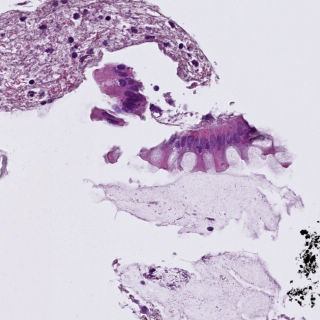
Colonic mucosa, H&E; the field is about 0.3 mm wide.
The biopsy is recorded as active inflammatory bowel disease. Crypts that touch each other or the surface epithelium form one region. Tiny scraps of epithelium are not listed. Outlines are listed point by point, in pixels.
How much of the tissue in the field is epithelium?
About 15%.
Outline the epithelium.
109,63 95,72 94,79 112,102 111,110 95,108 90,116 95,121 106,121 120,127 125,122 119,116 141,115 145,111 147,99 142,84 129,66
278,148 269,135 237,118 222,125 179,132 146,150 143,158 153,167 168,172 183,171 186,160 191,159 191,173 219,174 238,161 249,163 253,151 265,159 275,157